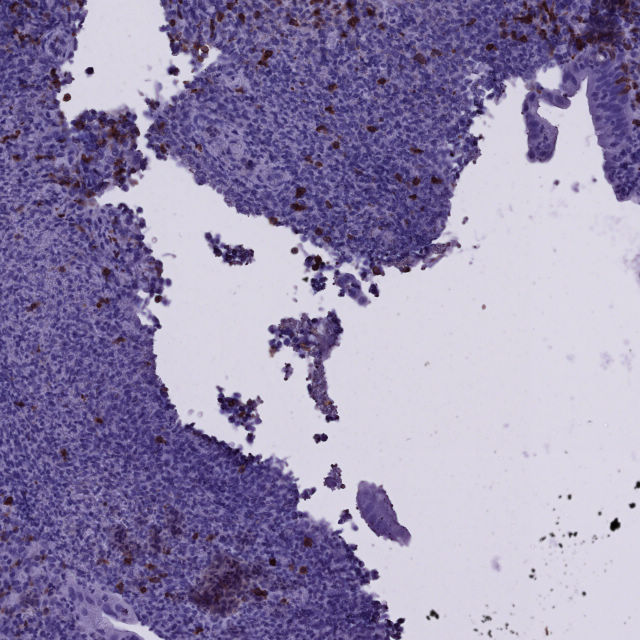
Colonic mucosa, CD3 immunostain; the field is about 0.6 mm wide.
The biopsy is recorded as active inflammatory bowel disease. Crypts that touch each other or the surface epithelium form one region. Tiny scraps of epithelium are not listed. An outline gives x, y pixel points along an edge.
Epithelium:
529,82 521,110 528,159 547,162 556,149 557,129 540,115 540,106 546,104 567,109 572,98 585,87 596,143 601,149 604,179 617,201 639,206 639,173 629,175 619,170 621,150 631,134 629,78 617,55 610,49 597,48 573,62 562,63 556,88 547,88 537,81
363,483 356,497 356,507 368,527 376,536 406,541 409,534 399,522 385,490 380,486
63,589 63,604 74,612 79,625 94,639 143,639 111,622 112,619 123,623 135,620 135,610 123,599 78,582 69,583
Epithelium makes up about 5% of the tissue, in 3 regions, 2 cut by the border.